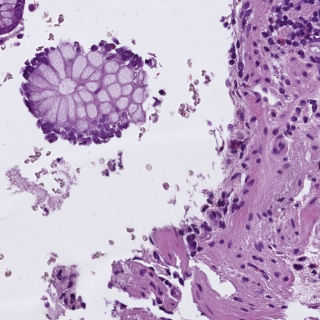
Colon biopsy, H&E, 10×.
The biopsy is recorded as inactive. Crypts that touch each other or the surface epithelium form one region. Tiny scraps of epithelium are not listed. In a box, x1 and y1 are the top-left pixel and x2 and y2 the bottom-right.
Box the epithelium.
x1=0 y1=0 x2=26 y2=36
x1=21 y1=42 x2=149 y2=146
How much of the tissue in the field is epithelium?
About 15%.